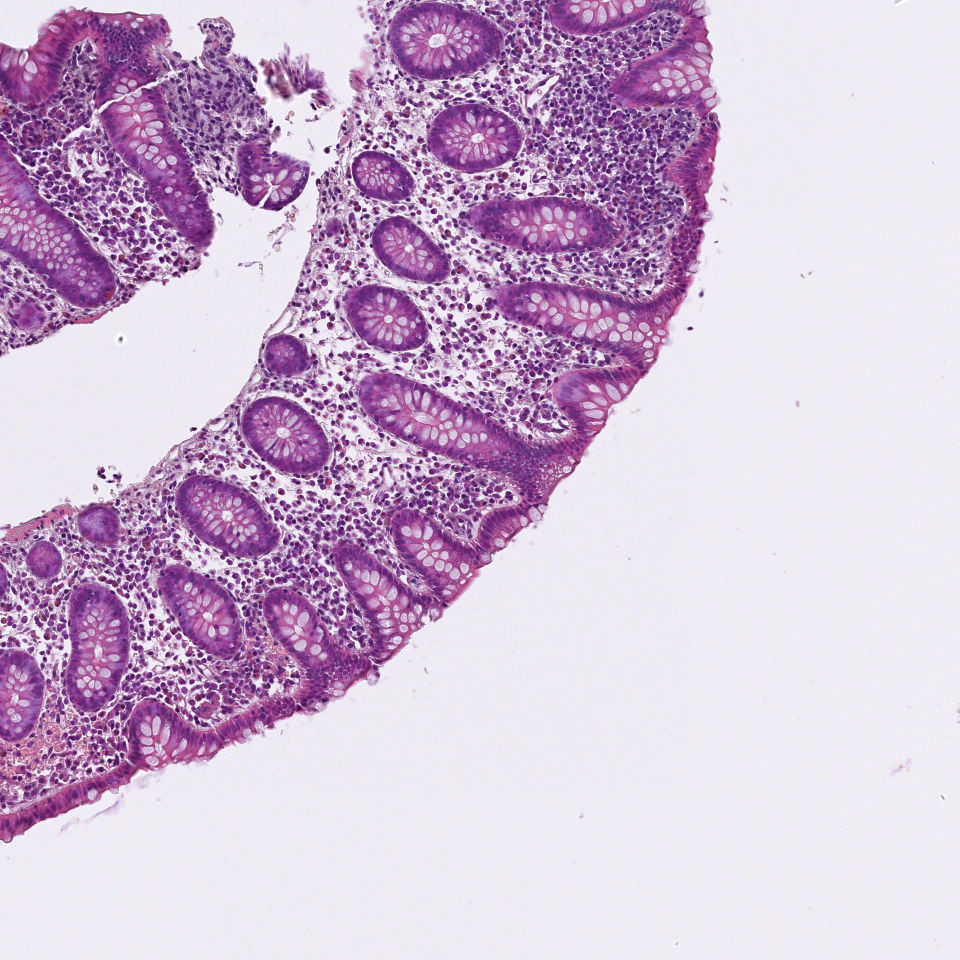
Colon biopsy, H&E, 10×.
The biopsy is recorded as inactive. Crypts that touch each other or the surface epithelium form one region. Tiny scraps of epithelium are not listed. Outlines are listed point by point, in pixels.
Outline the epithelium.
0,41 0,86 10,99 35,105 58,88 73,47 90,40 99,55 96,101 114,147 194,245 208,244 215,231 213,212 171,127 159,84 161,46 171,33 163,16 73,9 58,13 27,48
702,0 553,0 550,7 555,25 578,35 606,33 652,13 680,15 684,29 676,43 624,73 613,91 633,106 692,109 700,121 695,139 672,168 688,214 670,241 671,264 657,294 628,300 589,287 530,281 499,292 498,306 513,321 621,359 616,368 577,370 560,381 554,394 567,418 567,432 542,441 528,440 478,410 400,374 374,373 360,384 361,403 378,426 410,444 507,480 516,489 519,503 490,513 469,544 428,515 415,510 398,513 391,522 395,548 423,579 421,591 403,583 362,548 339,546 333,561 366,619 370,635 366,651 344,649 305,598 288,589 275,590 264,602 264,617 274,637 298,663 300,682 292,694 265,699 208,730 195,728 163,703 142,703 128,724 129,752 117,768 0,814 0,841 10,842 39,822 91,805 106,791 117,792 139,770 210,760 225,747 262,735 294,714 319,713 359,681 378,678 379,669 424,624 423,617 440,619 480,575 480,569 544,515 550,496 581,462 613,406 626,399 657,361 670,333 670,321 687,297 687,272 697,271 703,228 711,217 706,194 721,127 714,111 718,96 709,76 713,47
389,30 391,50 411,75 431,81 476,71 503,44 502,34 488,20 448,3 413,4 395,17
429,133 429,145 436,158 465,173 492,170 515,157 523,140 518,126 507,115 481,103 457,105 444,111
0,136 0,250 74,305 106,303 116,287 108,261 38,193
249,142 237,155 242,194 254,207 280,211 301,195 309,179 309,168 285,153 273,153 263,144
353,161 351,174 365,196 397,202 413,192 414,179 394,156 382,151 367,151
374,230 373,249 378,258 396,275 423,284 431,284 447,276 449,272 447,255 424,230 410,220 391,217
470,214 482,237 540,255 600,252 621,234 599,208 559,197 496,199
273,337 265,350 266,363 271,370 292,377 308,368 313,358 301,341 287,334
350,295 346,314 371,346 399,353 421,346 428,338 428,324 421,310 402,291 368,285
79,513 77,519 81,534 100,546 111,546 117,542 121,525 117,513 102,503 93,503
180,486 176,507 183,521 205,542 248,559 268,554 277,546 280,534 256,498 240,487 203,475 192,476
245,411 241,430 252,449 276,469 306,475 327,463 332,449 325,432 296,402 270,396
43,541 38,542 29,551 26,557 26,564 35,576 45,580 60,572 63,560 59,551 53,545
98,584 77,590 69,608 71,656 64,684 73,703 87,712 102,708 113,698 131,646 130,622 122,602
162,572 158,584 164,601 185,635 213,656 226,658 236,652 242,641 242,624 226,590 181,565
22,651 11,651 0,659 0,736 10,742 22,740 35,728 45,697 44,677 35,660
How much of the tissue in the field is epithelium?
About 40%.